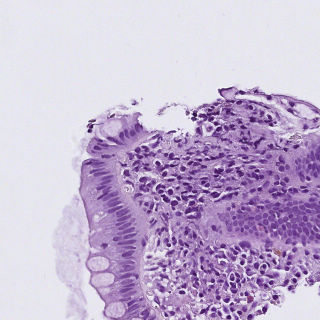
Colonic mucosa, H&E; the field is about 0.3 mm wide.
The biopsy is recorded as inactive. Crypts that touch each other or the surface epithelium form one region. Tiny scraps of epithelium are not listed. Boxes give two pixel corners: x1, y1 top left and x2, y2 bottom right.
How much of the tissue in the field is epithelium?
About 30%.
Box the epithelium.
x1=80 y1=113 x2=163 y2=319
x1=213 y1=193 x2=319 y2=247
x1=283 y1=135 x2=319 y2=182